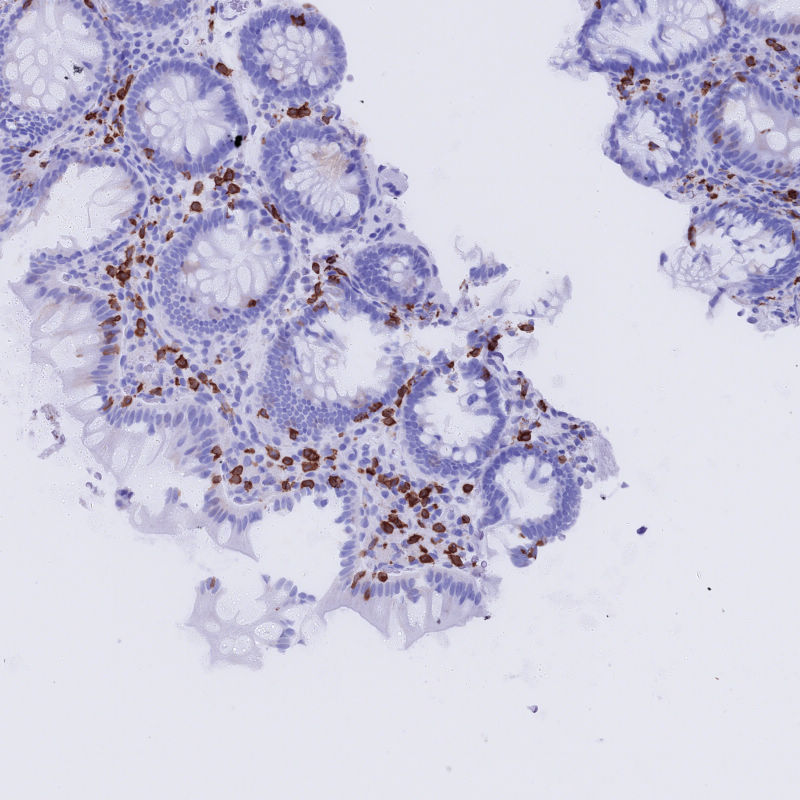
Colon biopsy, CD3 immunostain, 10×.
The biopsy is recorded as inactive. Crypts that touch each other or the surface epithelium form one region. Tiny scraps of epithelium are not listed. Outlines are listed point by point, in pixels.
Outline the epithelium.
24,0 0,30 0,258 6,240 28,224 36,225 42,214 49,214 46,206 51,192 70,166 77,168 78,177 94,168 111,170 92,193 88,208 97,203 96,194 118,192 109,203 118,209 110,220 118,221 114,228 108,227 100,237 94,235 86,248 71,235 68,247 58,242 54,248 39,248 29,256 21,278 8,284 19,303 16,321 29,321 29,343 19,342 29,351 29,363 36,366 32,374 49,365 50,380 61,382 60,392 68,399 82,390 92,392 68,403 66,411 82,424 81,436 95,462 114,478 128,477 147,440 158,436 158,444 148,450 147,466 164,460 174,474 207,480 198,510 181,499 176,487 167,490 165,502 178,509 190,528 204,529 218,548 256,561 249,532 266,513 289,513 305,496 312,496 319,509 332,499 341,504 334,523 343,526 347,538 339,544 340,570 322,598 299,591 285,577 272,582 264,573 260,577 263,591 255,600 265,605 265,611 254,621 240,624 239,610 230,619 218,614 217,602 226,592 218,578 209,577 199,585 186,624 209,645 210,662 257,670 263,666 262,645 280,653 295,642 305,646 303,632 291,628 284,615 294,607 306,611 305,624 315,619 322,625 327,623 326,614 350,609 385,639 397,626 404,635 405,650 431,633 484,618 489,613 489,590 455,571 431,566 395,577 371,574 371,552 361,546 360,494 354,480 340,473 324,473 266,502 236,506 225,496 220,473 225,426 210,405 196,401 174,406 135,404 118,396 122,309 115,299 66,284 60,276 131,234 143,217 149,192 140,173 117,155 64,147 40,160 55,137 96,101 107,83 113,50 102,21 85,0; excluding 50,351 52,348 59,344 61,341 70,337 74,340 75,344 74,349 72,351 71,347 66,342 65,350 62,352 65,355 72,353 77,360 82,359 83,363 78,366 71,366 66,368 59,367 54,359 51,357
107,0 125,22 144,30 158,30 178,22 196,0
157,63 129,89 125,113 130,135 165,174 183,179 205,176 249,135 237,89 194,61
243,25 240,66 266,95 283,103 316,100 341,82 347,67 343,38 317,12 275,6
275,127 262,139 259,168 294,217 321,234 356,226 371,206 372,177 364,154 330,125
571,62 590,73 661,77 718,57 744,35 799,42 799,8 776,14 771,6 778,0 597,0 575,35; excluding 629,31 642,27 646,23 653,22 655,23 653,31 650,35 642,39 644,44 654,55 653,58 647,54 640,52 627,43 627,39 631,38 631,36 628,33
671,95 652,93 631,102 606,134 605,149 611,160 645,186 673,183 689,175 697,128
704,101 698,125 712,151 744,177 799,183 799,94 739,75
255,202 239,199 200,214 162,253 153,303 179,333 232,335 263,319 277,298 293,246; excluding 220,234 227,236 237,235 239,237 239,248 251,256 243,262 244,266 250,272 248,288 246,290 241,288 238,290 238,298 234,303 230,302 226,297 219,299 214,291 205,290 203,287 205,282 213,281 219,275 219,272 212,266 213,260 217,259 229,262 232,259 230,254 220,246 217,240
366,247 353,262 360,289 341,277 328,277 318,299 277,331 255,383 260,422 280,440 321,442 406,396 403,444 418,470 443,479 476,472 494,452 506,424 499,381 480,359 471,356 456,364 440,351 409,390 413,365 401,343 392,340 382,346 376,368 386,376 375,386 342,395 327,373 346,361 348,349 346,339 326,324 331,314 344,323 362,317 373,335 391,336 402,329 402,321 370,298 411,308 432,281 428,261 409,244; excluding 435,382 438,379 444,379 448,392 455,394 458,391 459,381 464,381 467,390 460,399 461,407 464,412 474,417 488,417 490,419 489,430 482,432 479,436 471,436 464,445 455,442 447,443 435,424 427,419 430,413 425,410 429,399 438,395 438,387
463,257 464,261 474,261 476,263 468,269 468,281 475,287 487,286 491,282 496,282 503,278 509,270 494,255 485,255 479,247 469,251
799,229 755,205 737,200 714,204 691,220 670,277 681,278 689,288 714,284 711,311 724,297 766,297 799,275; excluding 699,237 713,236 718,229 722,229 723,235 731,238 731,249 735,253 728,262 722,265 718,260 713,259 715,255 718,255 721,252 720,249 714,246 709,247 705,244 700,244 698,242
537,442 504,450 486,467 478,488 481,516 475,538 482,543 489,535 503,534 498,529 505,527 526,539 506,550 518,569 531,565 539,548 570,530 582,503 583,481 570,462; excluding 508,466 520,463 522,465 520,472 524,477 524,483 534,491 548,493 547,505 552,509 550,514 544,514 532,519 522,519 511,515 512,502 514,501 522,506 524,504 524,498 521,493 517,493 512,488 510,480 506,477 505,469
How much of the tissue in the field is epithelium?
About 60%.